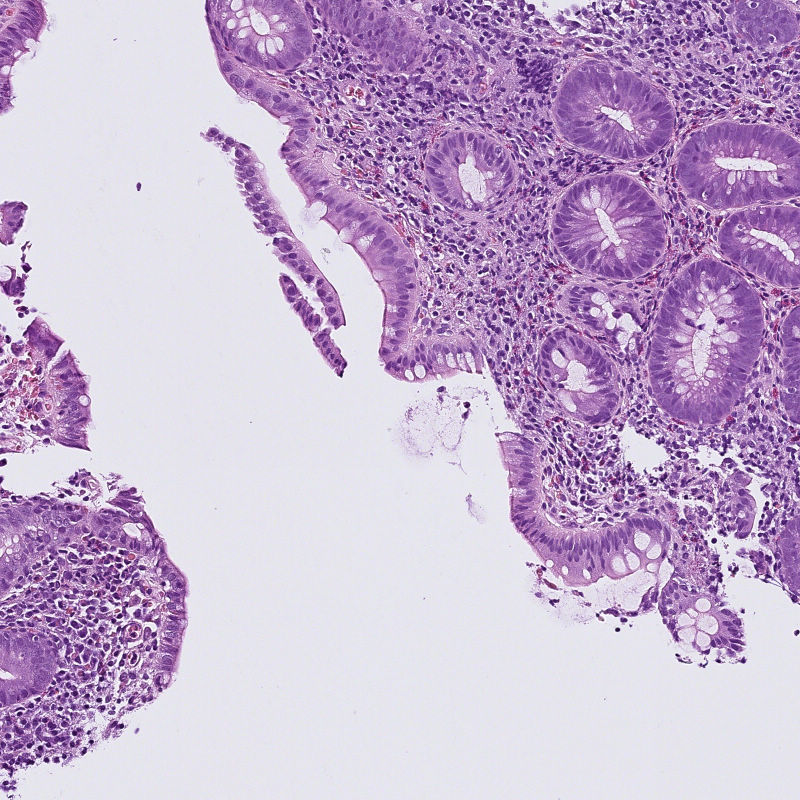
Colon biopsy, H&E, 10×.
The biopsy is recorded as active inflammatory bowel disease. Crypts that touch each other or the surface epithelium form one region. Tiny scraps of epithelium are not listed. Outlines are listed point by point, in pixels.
Epithelium:
43,0 15,0 15,14 0,34 0,110 13,88 12,68 29,51 28,42 38,41 46,23
206,0 205,19 224,77 236,92 289,127 280,155 308,203 325,207 324,220 344,234 382,290 379,356 386,371 410,383 479,371 484,356 469,338 409,344 418,289 412,254 371,207 347,193 315,159 313,118 306,106 241,67 245,62 276,72 305,60 312,49 305,14 293,0
311,0 335,28 388,69 406,70 419,56 421,42 403,19 364,0
569,74 554,117 563,136 576,146 615,159 639,160 671,138 674,109 651,83 594,60
677,157 685,190 712,208 799,195 799,143 766,124 717,123 696,133; excluding 716,159 717,158 722,159 744,159 745,158 756,159 760,161 766,161 774,164 776,166 776,168 774,170 755,170 751,168 748,168 744,170 742,169 728,169 720,166 716,162
737,5 735,26 746,41 756,46 787,44 798,32 798,20 781,1 751,0
18,202 6,202 1,207 4,221 1,225 0,242 4,245 11,245 14,242 14,235 22,224 24,208
238,143 234,148 235,170 246,204 257,225 272,238 279,260 316,293 315,299 322,307 316,313 294,280 286,274 280,278 285,298 311,333 321,355 333,368 342,371 347,367 347,361 330,335 333,329 343,326 346,321 340,297 292,231 269,190 257,158 249,147
443,138 426,161 426,177 436,197 464,214 493,210 516,183 517,172 507,150 476,131 458,131; excluding 468,157 473,158 474,167 484,176 486,195 482,201 474,200 472,195 464,189 460,179 459,168 466,163
581,181 562,199 552,221 557,248 572,266 589,275 629,280 643,274 666,244 661,210 628,176 601,175
735,213 719,235 723,253 771,283 785,288 799,286 799,209 759,207
13,268 10,270 10,276 8,279 3,280 0,278 0,285 5,294 8,296 21,297 24,295 28,276 26,274 18,276 16,270
36,318 27,328 24,336 28,340 28,344 37,348 51,364 50,372 59,402 60,417 57,439 65,447 86,450 88,447 86,428 91,419 88,386 73,365 72,356 63,351 58,353 63,341 46,322
555,331 540,350 539,375 552,394 569,397 574,418 591,425 608,421 620,401 615,366 577,332; excluding 571,361 576,361 585,367 587,372 585,378 596,388 593,392 587,392 582,389 572,390 566,386 569,376 568,365
564,295 563,303 567,313 607,340 616,344 619,342 624,332 619,321 624,314 635,323 639,321 634,306 617,289 586,283 576,284
712,258 689,266 669,287 648,361 660,407 678,420 705,425 722,419 745,392 765,332 756,292; excluding 708,310 713,314 716,320 716,324 722,329 713,333 716,341 710,344 709,357 706,362 704,371 697,378 691,379 687,375 687,368 682,366 680,362 685,360 692,353 694,339 697,333 704,328 704,326 699,324 697,321 700,319 701,315 706,310
786,319 783,326 782,365 784,370 782,402 792,420 799,424 799,307
1,510 0,599 16,584 31,559 82,535 95,535 153,562 152,580 159,585 165,619 151,682 158,690 168,687 178,667 188,625 185,599 189,587 168,557 156,529 143,527 143,505 136,491 122,491 108,507 99,510 70,502 61,504 41,494 25,496 20,506
67,479 68,483 73,487 85,488 88,490 92,490 96,483 95,477 84,468 80,468
522,418 518,430 510,432 500,445 511,489 510,518 515,527 528,528 528,543 543,562 551,564 554,575 578,587 604,576 619,580 640,569 659,568 673,535 657,519 634,515 600,530 577,532 561,529 545,517 540,500 541,442 536,428
736,471 731,477 731,518 736,534 743,538 752,530 757,504 748,488 751,479 743,472
55,650 29,634 0,631 0,671 11,675 0,676 0,709 46,688 57,664
669,582 659,594 658,610 673,636 678,639 683,630 680,616 693,611 695,631 709,638 703,653 707,655 715,648 719,655 735,657 745,642 744,625 738,614 727,607 717,589 711,587 707,592 699,592 695,583
799,516 788,523 780,535 785,580 790,587 799,591
Epithelium makes up about 40% of the tissue, in 24 regions, 12 cut by the border.